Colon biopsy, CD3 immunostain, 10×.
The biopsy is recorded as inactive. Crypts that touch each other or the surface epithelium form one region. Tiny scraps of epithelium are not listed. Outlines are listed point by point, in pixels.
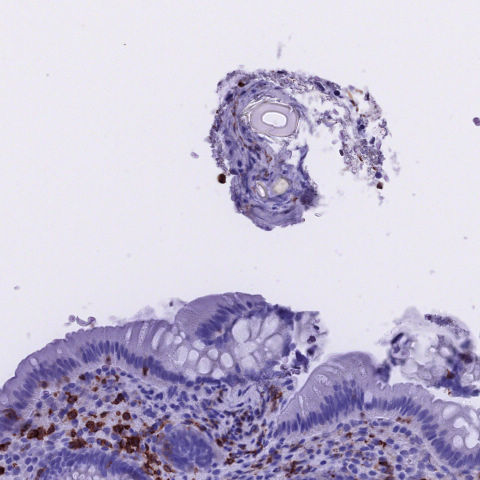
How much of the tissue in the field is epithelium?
About 40%.
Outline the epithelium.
328,329 318,310 240,291 185,300 171,318 80,330 28,356 0,387 0,437 43,390 97,365 116,364 188,388 243,386 312,367 324,354
479,356 470,342 443,333 421,354 408,329 381,360 361,352 336,355 281,407 277,440 309,436 354,416 384,415 418,431 452,468 478,468 479,409 461,401 479,396
35,479 151,479 133,463 99,450 68,449 47,455
161,437 159,447 161,455 180,470 201,472 209,468 218,458 211,443 196,430 175,429